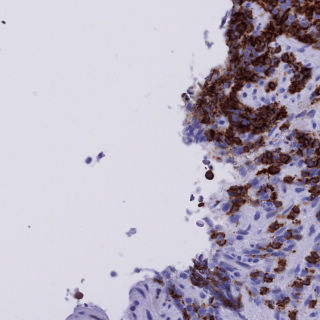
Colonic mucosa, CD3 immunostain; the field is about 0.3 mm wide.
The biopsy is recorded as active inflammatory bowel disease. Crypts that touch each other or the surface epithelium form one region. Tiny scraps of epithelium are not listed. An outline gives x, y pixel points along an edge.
There is no epithelium in this field.